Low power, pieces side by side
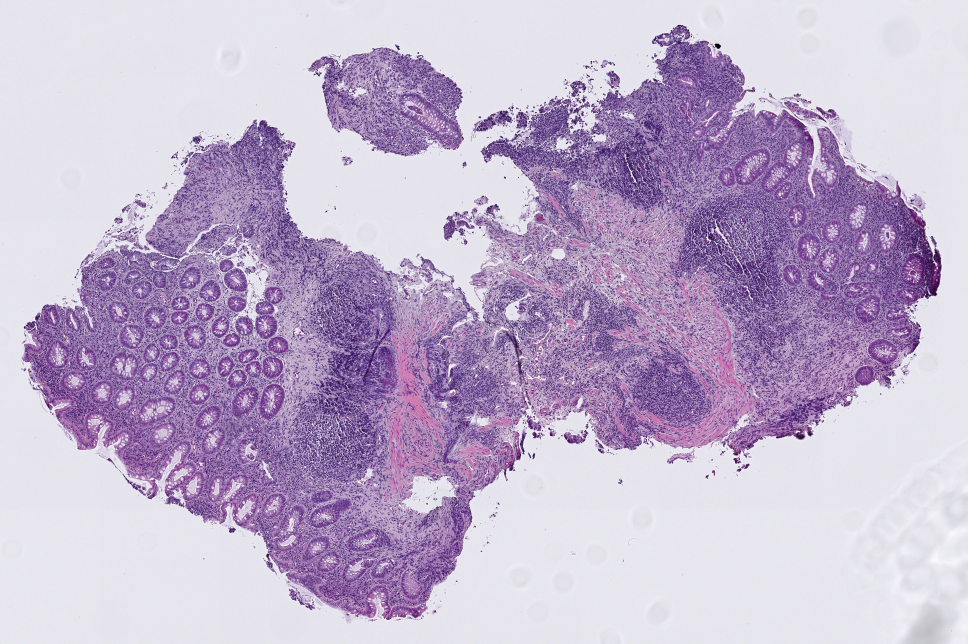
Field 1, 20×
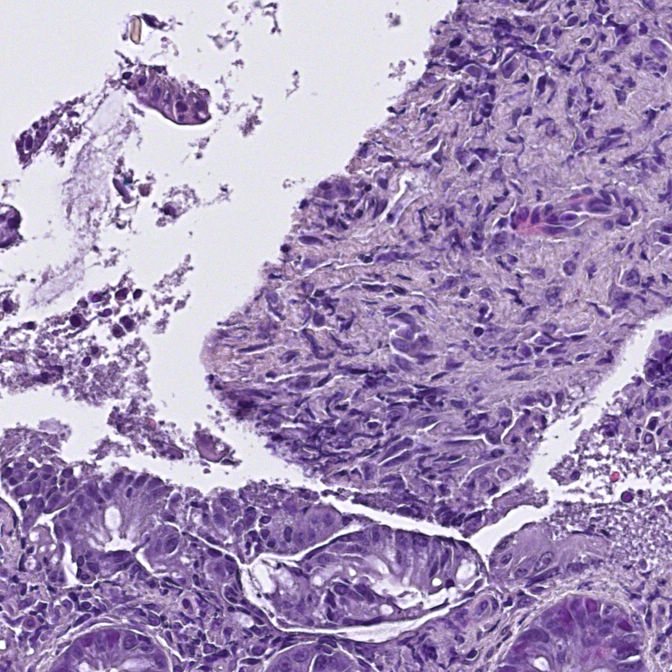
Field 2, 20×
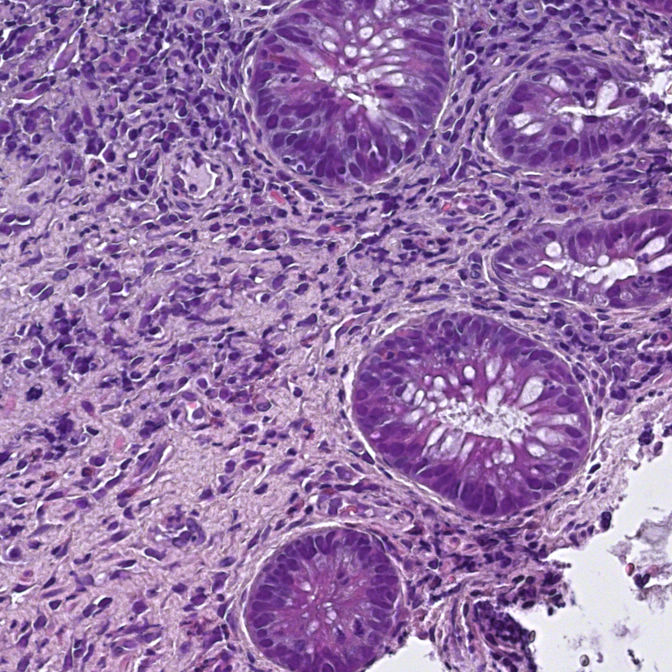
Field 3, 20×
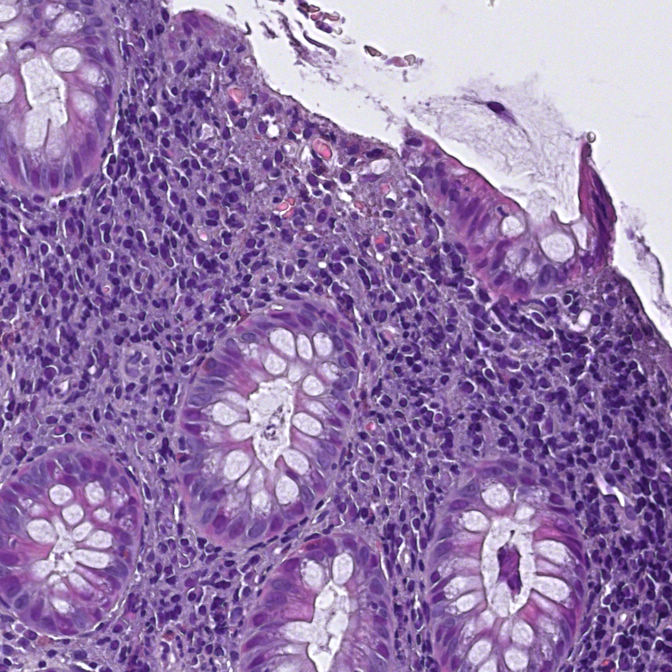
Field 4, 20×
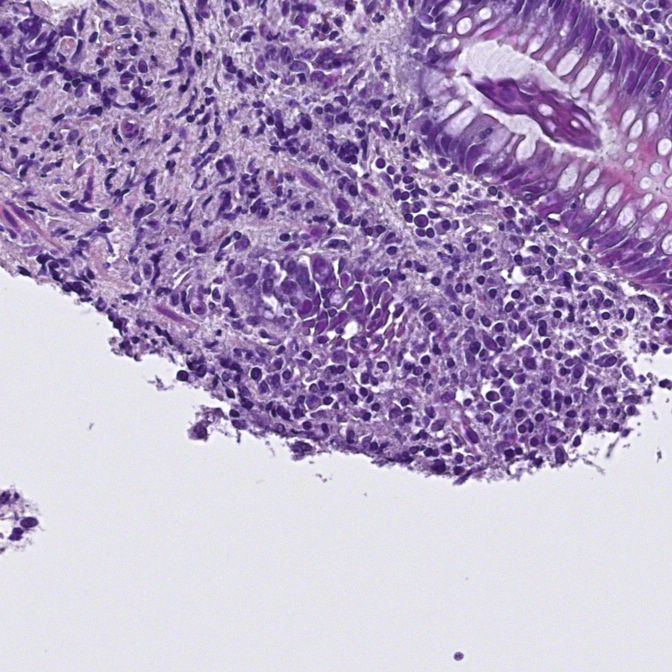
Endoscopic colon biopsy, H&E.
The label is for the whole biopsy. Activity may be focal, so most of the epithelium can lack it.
Inflammatory bowel disease, active.